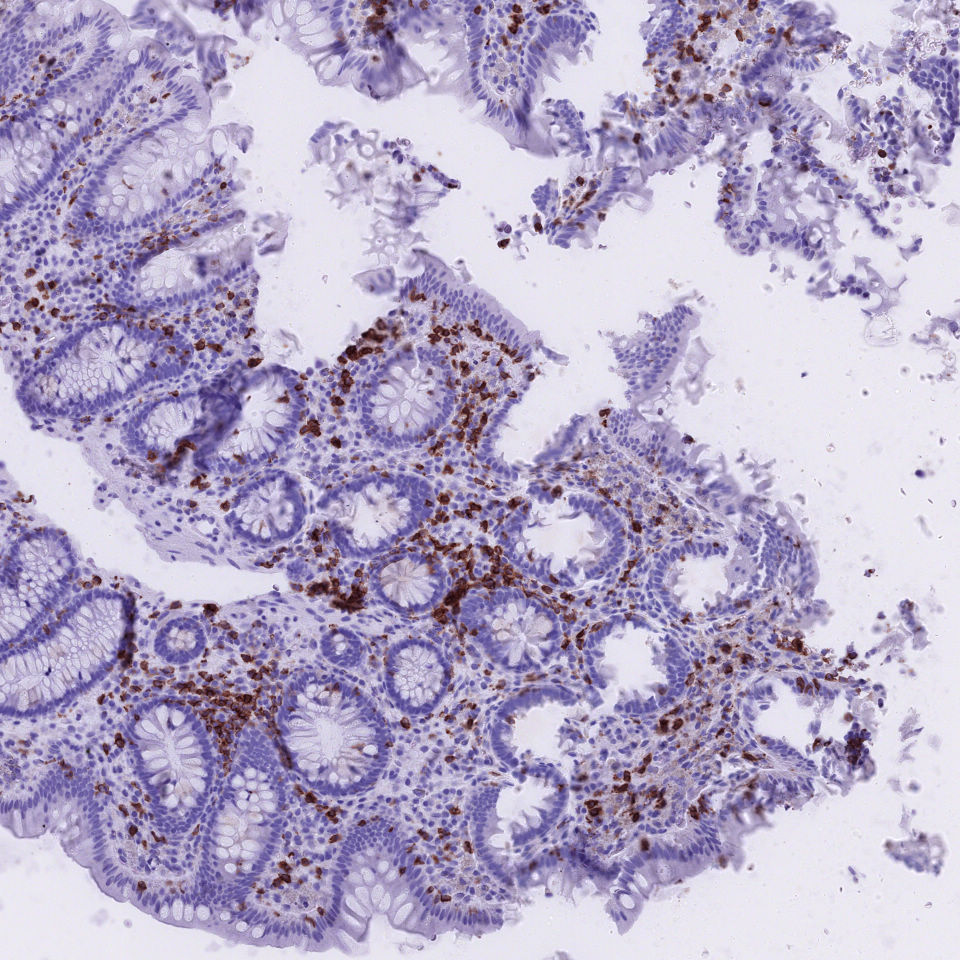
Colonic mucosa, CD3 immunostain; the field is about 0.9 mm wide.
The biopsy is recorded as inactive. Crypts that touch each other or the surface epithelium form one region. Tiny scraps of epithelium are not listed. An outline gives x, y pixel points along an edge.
Epithelium:
(21, 0) (0, 26) (0, 102) (44, 54) (81, 38) (87, 51) (72, 73) (0, 123) (0, 230) (49, 190) (118, 97) (144, 81) (166, 105) (163, 117) (123, 138) (71, 200) (64, 236) (80, 247) (118, 241) (164, 221) (201, 190) (209, 216) (125, 264) (112, 301) (148, 316) (219, 293) (254, 261) (236, 198) (246, 189) (238, 159) (225, 161) (227, 151) (214, 148) (219, 132) (246, 153) (254, 132) (233, 121) (210, 125) (227, 61) (236, 69) (245, 62) (233, 50) (238, 42) (199, 33) (171, 0) (137, 0) (129, 16) (103, 0)
(181, 0) (183, 7) (232, 14) (245, 36) (265, 19) (324, 86) (351, 85) (386, 102) (425, 83) (433, 94) (453, 95) (468, 109) (483, 102) (478, 119) (512, 147) (543, 158) (586, 160) (591, 154) (574, 105) (564, 98) (542, 98) (545, 78) (559, 78) (562, 57) (573, 64) (580, 53) (591, 50) (586, 42) (590, 27) (570, 16) (551, 16) (541, 23) (528, 47) (517, 92) (506, 99) (482, 78) (486, 29) (480, 0) (416, 0) (386, 27) (378, 55) (360, 51) (350, 41) (349, 0); excluding (408, 46) (410, 44) (427, 44) (431, 42) (435, 49) (443, 49) (445, 51) (441, 59) (442, 61) (451, 59) (452, 64) (442, 72) (436, 68) (433, 68) (429, 72) (426, 71) (410, 55)
(326, 121) (308, 144) (314, 163) (325, 163) (333, 171) (344, 166) (336, 175) (339, 189) (334, 198) (346, 203) (352, 196) (362, 195) (390, 210) (379, 211) (370, 227) (373, 237) (369, 240) (369, 252) (378, 256) (379, 264) (357, 274) (355, 283) (373, 296) (396, 294) (401, 302) (423, 304) (437, 319) (495, 344) (521, 376) (520, 389) (503, 403) (484, 431) (477, 460) (490, 474) (514, 484) (560, 460) (590, 424) (588, 415) (572, 417) (531, 463) (520, 459) (509, 463) (496, 444) (502, 439) (503, 430) (510, 427) (512, 409) (522, 402) (540, 374) (540, 361) (534, 354) (541, 352) (556, 362) (562, 357) (545, 344) (538, 332) (529, 330) (469, 277) (456, 273) (442, 259) (415, 245) (411, 228) (427, 209) (437, 204) (441, 193) (430, 188) (420, 173) (406, 181) (393, 181) (388, 177) (387, 163) (379, 161) (390, 151) (385, 141) (378, 145) (378, 136) (366, 136) (346, 120)
(834, 19) (804, 0) (766, 0) (786, 24) (784, 44) (770, 46) (744, 67) (732, 98) (707, 96) (679, 108) (650, 140) (626, 130) (603, 133) (597, 156) (604, 162) (604, 186) (561, 227) (554, 243) (569, 249) (577, 240) (590, 247) (616, 204) (651, 203) (653, 192) (646, 186) (650, 177) (683, 164) (717, 135) (724, 142) (714, 157) (722, 162) (740, 159) (746, 141) (766, 129) (772, 136) (772, 156) (763, 164) (761, 179) (738, 173) (722, 186) (716, 220) (727, 244) (740, 255) (777, 249) (813, 261) (824, 275) (813, 275) (807, 291) (820, 300) (847, 294) (865, 301) (880, 295) (885, 282) (867, 259) (854, 259) (866, 278) (837, 273) (835, 252) (843, 244) (835, 221) (839, 207) (856, 199) (857, 183) (824, 162) (816, 144) (822, 136) (819, 124) (830, 128) (826, 137) (835, 142) (872, 128) (869, 103) (841, 87) (836, 96) (845, 110) (842, 125) (795, 85) (836, 55) (841, 36) (831, 28)
(682, 0) (646, 0) (654, 8) (641, 26) (646, 41) (642, 61) (645, 65) (654, 65) (680, 45) (683, 39)
(919, 60) (908, 75) (910, 81) (933, 100) (943, 100) (949, 112) (949, 121) (952, 126) (958, 126) (958, 61) (946, 56) (931, 56)
(553, 178) (548, 178) (542, 184) (535, 187) (531, 195) (531, 200) (534, 205) (543, 212) (549, 211) (558, 200) (558, 183)
(193, 347) (168, 327) (122, 317) (94, 320) (51, 349) (22, 378) (15, 395) (28, 417) (96, 415) (146, 386) (181, 376)
(305, 386) (279, 364) (250, 373) (231, 368) (208, 385) (147, 403) (124, 425) (121, 440) (149, 461) (190, 456) (199, 481) (238, 475) (273, 460) (297, 437); excluding (263, 387) (264, 388) (263, 392) (267, 396) (264, 399) (264, 401) (267, 402) (268, 404) (266, 408) (260, 413) (261, 415) (260, 424) (255, 426) (249, 420) (246, 419) (244, 409) (252, 398) (251, 393)
(437, 345) (402, 346) (363, 387) (359, 423) (374, 445) (408, 448) (433, 436) (455, 413) (457, 376)
(645, 313) (642, 330) (611, 337) (628, 406) (608, 408) (601, 425) (632, 458) (688, 484) (730, 527) (729, 540) (689, 539) (662, 551) (649, 582) (669, 613) (687, 623) (736, 615) (785, 587) (798, 604) (797, 622) (811, 627) (828, 610) (814, 598) (820, 579) (817, 558) (790, 508) (766, 493) (771, 480) (752, 493) (743, 492) (724, 456) (699, 459) (709, 447) (682, 434) (659, 410) (659, 402) (677, 389) (692, 402) (704, 393) (702, 364) (695, 370) (688, 367) (687, 375) (673, 382) (700, 314) (685, 303) (686, 297) (659, 316); excluding (724, 559) (726, 563) (723, 574) (727, 582) (725, 592) (717, 592) (713, 603) (706, 600) (701, 610) (693, 612) (682, 603) (686, 593) (683, 591) (677, 594) (675, 587) (682, 583) (683, 564) (689, 559)
(294, 476) (275, 471) (248, 483) (231, 498) (226, 507) (228, 522) (240, 540) (270, 547) (291, 539) (302, 528) (307, 508) (304, 490)
(433, 487) (413, 475) (365, 474) (328, 490) (317, 506) (333, 541) (346, 555) (364, 559) (427, 522) (435, 510); excluding (360, 504) (373, 513) (375, 523) (379, 524) (383, 530) (378, 536) (373, 538) (363, 534) (361, 536) (363, 540) (361, 544) (356, 539) (357, 530) (353, 526) (358, 519) (358, 507)
(499, 537) (514, 568) (561, 588) (602, 578) (627, 547) (625, 524) (607, 503) (538, 482) (528, 485); excluding (535, 502) (542, 505) (546, 512) (549, 505) (561, 501) (570, 511) (562, 512) (558, 516) (559, 519) (576, 519) (584, 515) (588, 518) (591, 524) (588, 535) (592, 542) (581, 549) (583, 554) (588, 554) (580, 559) (573, 556) (567, 558) (563, 566) (560, 563) (555, 565) (554, 554) (543, 555) (528, 545) (530, 539) (524, 535) (524, 532) (528, 529) (545, 526) (545, 517) (540, 515) (538, 509) (535, 511) (533, 509)
(874, 766) (868, 758) (847, 755) (839, 740) (820, 731) (819, 717) (841, 694) (851, 704) (858, 700) (850, 686) (768, 672) (745, 688) (741, 710) (747, 729) (780, 764) (779, 770) (760, 774) (743, 788) (705, 790) (687, 811) (684, 830) (668, 839) (645, 840) (623, 859) (605, 863) (571, 845) (528, 861) (514, 858) (517, 848) (554, 828) (569, 800) (560, 770) (535, 761) (528, 749) (518, 751) (513, 742) (517, 720) (546, 703) (570, 707) (580, 720) (587, 716) (585, 704) (592, 711) (597, 709) (602, 694) (616, 679) (614, 666) (603, 661) (606, 639) (622, 639) (628, 625) (658, 635) (657, 643) (649, 635) (647, 642) (664, 679) (646, 685) (643, 692) (622, 689) (614, 711) (629, 717) (653, 715) (674, 705) (686, 692) (691, 664) (678, 641) (629, 613) (598, 623) (588, 634) (584, 646) (588, 685) (583, 691) (528, 686) (498, 707) (491, 746) (512, 769) (512, 778) (477, 789) (462, 810) (471, 817) (478, 858) (502, 887) (497, 903) (467, 905) (440, 894) (429, 880) (425, 858) (410, 831) (387, 811) (364, 815) (347, 827) (329, 869) (327, 889) (313, 912) (286, 915) (259, 902) (259, 886) (280, 853) (287, 829) (289, 790) (282, 768) (323, 796) (347, 799) (375, 787) (392, 759) (393, 732) (375, 701) (359, 687) (316, 670) (304, 671) (287, 685) (274, 728) (256, 725) (243, 736) (237, 760) (203, 830) (197, 867) (186, 878) (143, 878) (123, 864) (111, 839) (100, 781) (87, 764) (63, 760) (24, 791) (8, 792) (0, 786) (0, 825) (16, 839) (38, 839) (47, 833) (56, 837) (64, 854) (86, 869) (108, 898) (128, 902) (165, 925) (191, 927) (235, 945) (343, 952) (350, 941) (364, 944) (373, 920) (425, 940) (447, 932) (480, 939) (514, 922) (516, 907) (527, 905) (530, 891) (541, 887) (546, 896) (571, 897) (578, 890) (583, 896) (605, 897) (609, 918) (626, 933) (645, 903) (661, 890) (709, 868) (739, 868) (745, 859) (744, 838) (770, 827) (768, 815) (777, 809) (799, 808) (809, 801) (820, 777) (845, 791) (867, 780); excluding (549, 788) (551, 791) (542, 798) (540, 804) (534, 805) (531, 808) (537, 814) (529, 814) (525, 810) (521, 810) (507, 827) (509, 840) (502, 846) (494, 845) (492, 843) (492, 837) (504, 832) (499, 826) (502, 817) (497, 812) (497, 804) (501, 792) (507, 788) (513, 788) (515, 791) (520, 792) (522, 785) (528, 778) (535, 786); excluding (777, 683) (788, 687) (800, 706) (812, 707) (817, 717) (809, 726) (812, 741) (805, 753) (784, 738) (764, 734) (756, 729) (761, 713) (770, 707) (771, 702) (778, 700)
(56, 527) (24, 533) (0, 565) (0, 714) (40, 718) (88, 694) (122, 659) (134, 635) (133, 600) (101, 588) (79, 596) (56, 622) (36, 631) (63, 602) (79, 571) (76, 548)
(192, 617) (173, 619) (157, 633) (155, 649) (164, 660) (181, 664) (194, 660) (201, 654) (205, 647) (205, 632) (201, 624)
(324, 633) (321, 650) (326, 658) (344, 668) (355, 668) (361, 664) (365, 657) (365, 648) (355, 633) (347, 627) (334, 627)
(415, 549) (380, 557) (372, 564) (371, 585) (385, 605) (403, 615) (422, 613) (441, 601) (446, 589) (446, 572) (441, 561)
(411, 637) (396, 643) (388, 651) (385, 687) (403, 713) (427, 715) (438, 708) (450, 692) (455, 667) (435, 644)
(468, 598) (460, 609) (462, 627) (505, 671) (537, 671) (561, 649) (557, 616) (529, 593) (514, 589)
(162, 696) (128, 714) (125, 737) (156, 829) (179, 837) (208, 802) (215, 758) (198, 714) (181, 699)
(886, 843) (885, 849) (893, 859) (916, 872) (938, 874) (943, 866) (945, 849) (935, 837) (921, 833) (914, 838)
Epithelium makes up about 55% of the tissue, in 23 regions, 7 cut by the border.